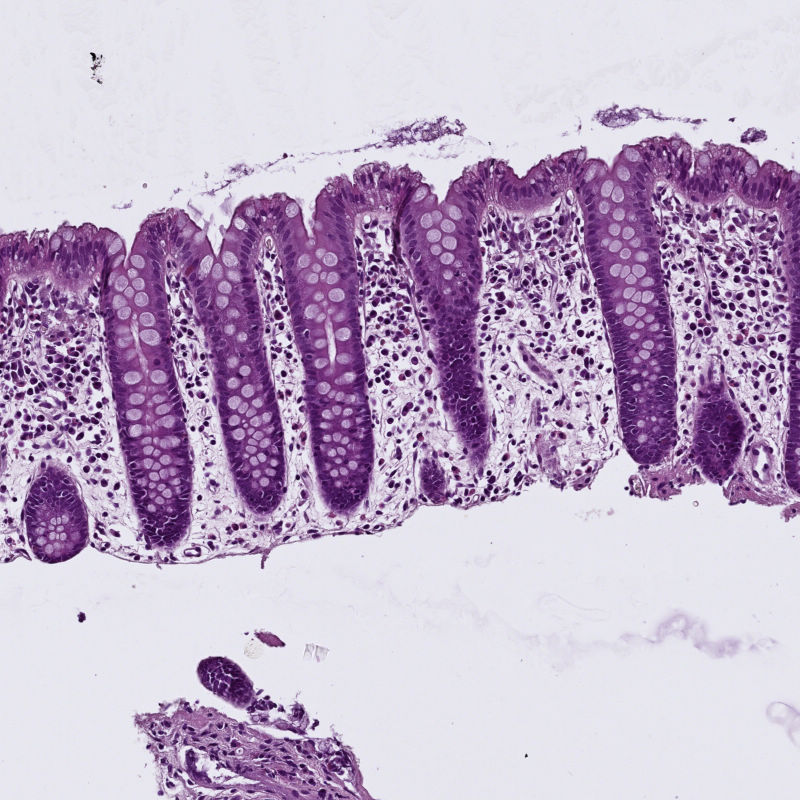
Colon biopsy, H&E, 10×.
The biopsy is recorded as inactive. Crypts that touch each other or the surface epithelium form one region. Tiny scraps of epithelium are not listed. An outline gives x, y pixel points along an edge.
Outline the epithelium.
799,494 799,172 761,162 740,147 698,148 677,136 626,145 610,164 582,147 523,175 488,159 466,170 441,200 407,167 373,162 326,186 309,220 287,194 245,200 215,250 208,229 180,209 149,218 129,247 119,233 88,222 63,225 49,236 0,235 0,333 13,279 48,276 67,290 87,289 98,297 132,504 147,542 168,551 190,526 194,498 186,405 172,354 168,258 190,284 210,349 229,471 247,506 263,516 284,497 287,471 256,277 262,244 272,239 304,369 319,492 331,510 349,516 369,493 375,465 354,246 366,214 390,212 401,229 417,294 433,316 442,406 467,461 479,469 492,445 476,346 484,212 498,206 531,213 571,195 581,208 585,250 609,327 622,440 634,460 649,466 669,454 679,432 677,340 653,210 655,185 665,183 707,206 739,200 777,213 783,225 790,286 784,466 788,485
707,374 698,393 691,454 707,478 722,480 740,457 746,427 725,383
50,466 31,486 22,517 28,543 37,558 57,564 82,551 90,524 73,477 59,466
426,458 420,469 419,477 425,494 432,502 437,502 445,493 445,474 434,459
199,665 197,674 208,690 238,707 249,703 254,690 238,665 225,657 210,657
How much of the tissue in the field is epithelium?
About 45%.